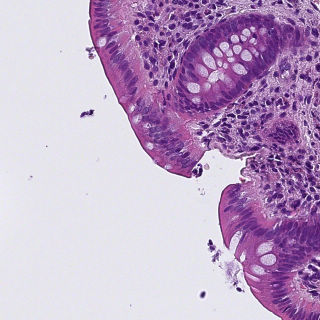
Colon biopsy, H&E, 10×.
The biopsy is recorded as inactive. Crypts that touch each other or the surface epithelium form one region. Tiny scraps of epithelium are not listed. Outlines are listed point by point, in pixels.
Epithelium makes up about 50% of the tissue, in 3 regions, 2 cut by the border.
Epithelium:
89,0 93,46 141,147 161,167 191,177 203,155 190,124 231,104 281,54 303,48 308,40 302,29 267,14 228,18 193,42 172,88 160,98 148,88 125,22 124,0
261,133 265,138 280,143 294,142 300,134 298,127 293,122 281,119 266,125
230,184 220,198 219,224 255,297 281,319 319,319 319,303 296,286 298,270 319,255 319,213 271,218 253,180